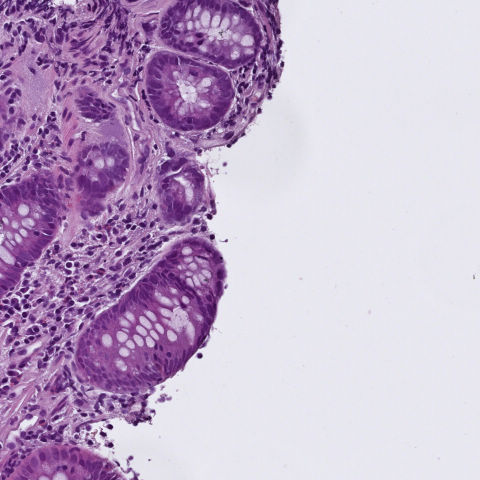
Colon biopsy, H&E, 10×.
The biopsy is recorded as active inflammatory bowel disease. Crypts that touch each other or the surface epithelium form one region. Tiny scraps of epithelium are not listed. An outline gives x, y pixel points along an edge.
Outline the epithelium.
1,92 0,92 0,150 5,147 10,139 8,132 10,108 8,101
94,87 81,87 75,98 88,138 73,150 69,168 34,172 0,191 0,300 53,241 67,206 85,220 94,218 129,175 126,131 117,111
230,0 174,0 156,21 162,43 192,55 160,52 146,69 148,99 162,121 174,129 206,130 230,108 235,93 232,82 208,62 234,68 254,61 262,49 264,38 249,11
213,245 200,238 175,243 90,325 75,355 83,382 110,392 142,392 187,364 205,344 223,294 223,259
183,154 167,160 156,173 159,210 171,225 194,215 206,194 206,180 200,168
10,479 126,479 108,460 65,445 37,450
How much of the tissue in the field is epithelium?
About 40%.